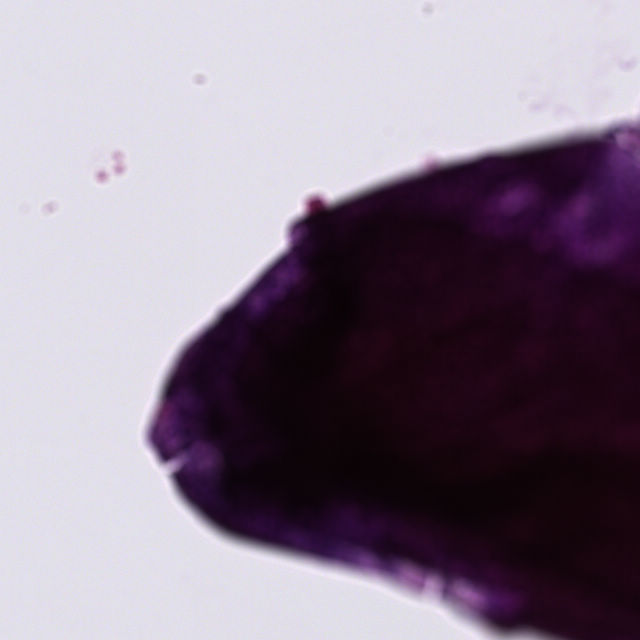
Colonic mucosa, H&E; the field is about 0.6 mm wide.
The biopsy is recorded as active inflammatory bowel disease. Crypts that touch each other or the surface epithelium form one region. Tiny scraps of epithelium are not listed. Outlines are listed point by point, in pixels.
There is no epithelium in this field.